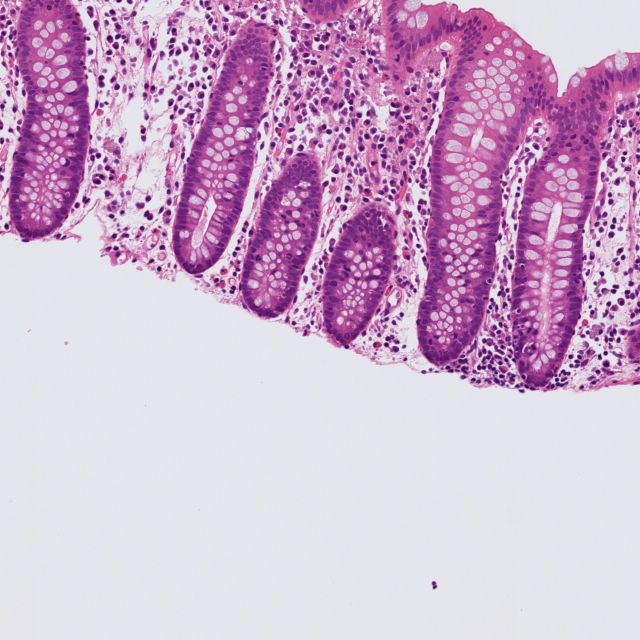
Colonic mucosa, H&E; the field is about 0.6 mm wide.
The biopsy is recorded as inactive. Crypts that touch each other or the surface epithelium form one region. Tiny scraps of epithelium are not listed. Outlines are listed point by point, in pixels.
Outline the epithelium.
71,0 22,0 16,29 26,111 13,156 9,212 17,232 29,240 63,224 85,173 91,134 87,32
256,20 241,29 226,55 185,168 172,249 180,266 195,275 217,263 229,245 254,169 274,73 270,29
298,0 322,21 378,1 386,57 396,70 442,45 452,49 432,144 428,278 416,323 420,350 436,365 457,358 480,330 496,273 503,174 535,121 550,127 551,143 524,186 511,301 517,369 543,387 562,365 582,314 584,237 601,141 617,98 639,91 639,52 585,68 560,92 551,60 481,9
313,153 299,153 273,183 244,260 242,298 264,319 291,307 318,236 323,174
375,204 361,208 348,221 326,270 323,327 329,339 340,345 349,344 366,329 396,262 395,221 386,208
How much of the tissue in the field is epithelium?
About 50%.